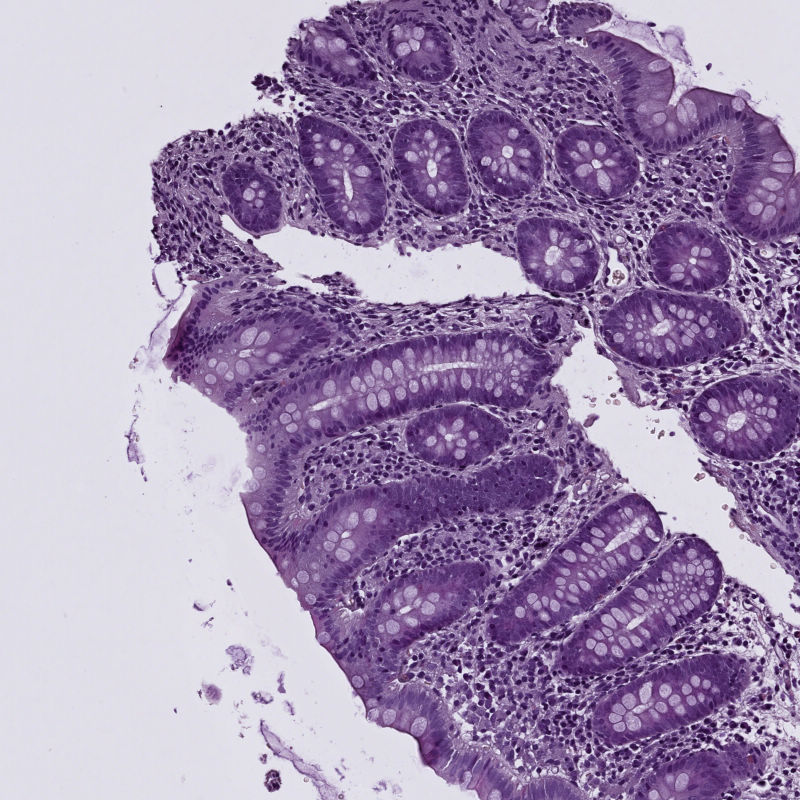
Colon biopsy, H&E, 10×.
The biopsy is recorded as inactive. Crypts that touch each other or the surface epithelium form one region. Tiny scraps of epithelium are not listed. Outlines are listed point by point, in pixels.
Epithelium makes up about 50% of the tissue, in 18 regions, 4 cut by the border.
Epithelium:
(300, 28) (289, 44) (289, 53) (299, 62) (350, 89) (365, 89) (376, 80) (371, 63) (338, 19) (312, 20)
(307, 116) (298, 126) (299, 153) (323, 209) (347, 234) (374, 232) (383, 223) (388, 194) (373, 152) (336, 123)
(400, 8) (387, 20) (385, 29) (387, 52) (395, 66) (418, 82) (438, 83) (447, 79) (456, 64) (449, 37) (429, 18) (410, 8)
(404, 124) (393, 147) (403, 185) (419, 205) (435, 215) (457, 214) (467, 203) (470, 188) (455, 136) (435, 119)
(481, 113) (468, 129) (469, 152) (479, 177) (501, 196) (518, 198) (530, 194) (544, 176) (543, 150) (538, 139) (523, 122) (499, 110)
(485, 0) (528, 43) (574, 40) (575, 48) (613, 83) (629, 132) (645, 150) (668, 155) (705, 138) (725, 136) (734, 161) (725, 198) (729, 223) (772, 248) (799, 236) (796, 156) (777, 123) (746, 98) (694, 87) (675, 100) (677, 80) (670, 62) (602, 30) (612, 14) (595, 2) (564, 2) (550, 9) (549, 0)
(561, 137) (556, 146) (558, 166) (584, 193) (607, 200) (625, 194) (640, 172) (638, 160) (612, 134) (582, 125)
(236, 163) (222, 179) (232, 215) (239, 226) (251, 234) (270, 234) (279, 228) (283, 218) (281, 194) (256, 167)
(518, 227) (515, 243) (520, 265) (543, 290) (571, 294) (595, 279) (600, 252) (589, 233) (568, 221) (533, 217)
(690, 223) (665, 225) (649, 246) (659, 281) (687, 295) (640, 290) (602, 320) (610, 349) (648, 368) (677, 368) (717, 356) (743, 336) (736, 308) (693, 295) (722, 285) (732, 262) (717, 238)
(199, 286) (171, 331) (165, 363) (175, 380) (223, 407) (247, 435) (247, 521) (369, 720) (408, 734) (425, 765) (480, 799) (591, 799) (558, 777) (516, 777) (497, 755) (464, 740) (440, 697) (419, 683) (397, 683) (404, 654) (458, 621) (484, 594) (486, 568) (464, 562) (416, 570) (390, 583) (362, 615) (347, 609) (350, 582) (401, 537) (451, 519) (527, 510) (547, 499) (558, 480) (552, 460) (520, 455) (461, 479) (418, 476) (363, 487) (312, 517) (297, 510) (301, 461) (311, 448) (436, 403) (519, 409) (551, 371) (545, 349) (507, 329) (437, 333) (308, 372) (255, 403) (249, 395) (255, 383) (327, 348) (333, 332) (317, 315) (289, 307) (225, 315) (218, 303) (236, 290) (236, 275)
(551, 307) (544, 308) (537, 312) (530, 320) (531, 333) (533, 337) (540, 342) (552, 341) (561, 330) (561, 319) (557, 312)
(770, 375) (721, 381) (695, 401) (690, 426) (703, 446) (729, 460) (754, 462) (792, 444) (799, 427) (799, 392)
(406, 430) (406, 441) (413, 453) (427, 462) (456, 470) (492, 454) (504, 445) (508, 436) (500, 420) (464, 406) (450, 406) (423, 414)
(651, 502) (629, 494) (583, 525) (496, 605) (487, 624) (489, 637) (499, 645) (521, 642) (587, 611) (661, 542) (664, 526)
(713, 548) (700, 538) (672, 546) (581, 624) (561, 648) (557, 665) (579, 677) (611, 672) (700, 618) (716, 602) (724, 579)
(750, 667) (733, 654) (707, 654) (659, 668) (602, 703) (594, 728) (607, 742) (622, 745) (698, 721) (740, 697)
(767, 760) (745, 742) (729, 745) (718, 755) (693, 753) (650, 774) (632, 799) (719, 799) (734, 782) (763, 771)